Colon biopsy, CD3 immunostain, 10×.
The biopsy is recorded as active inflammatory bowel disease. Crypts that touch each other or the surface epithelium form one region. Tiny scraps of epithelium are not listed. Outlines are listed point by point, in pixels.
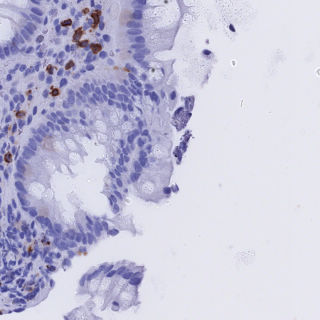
Epithelium makes up about 60% of the tissue, in 3 regions, 3 cut by the border.
Epithelium:
50,0 0,1 0,19 8,22 8,28 0,38 0,63 18,57 33,42 45,24
185,0 119,0 117,63 68,88 29,131 15,197 58,249 133,232 130,195 159,205 174,193 175,136 196,98 179,92 175,63 162,55 192,14; excluding 84,140 103,147 103,156 97,161 105,167 101,193 106,199 111,216 106,212 95,214 77,204 71,216 67,218 64,215 66,210 55,196 53,176 56,173 74,175 73,156 83,160 88,154 83,144
145,271 138,265 122,261 104,262 83,273 76,293 86,301 72,309 65,319 104,319 96,313 96,298 102,311 122,312 138,307